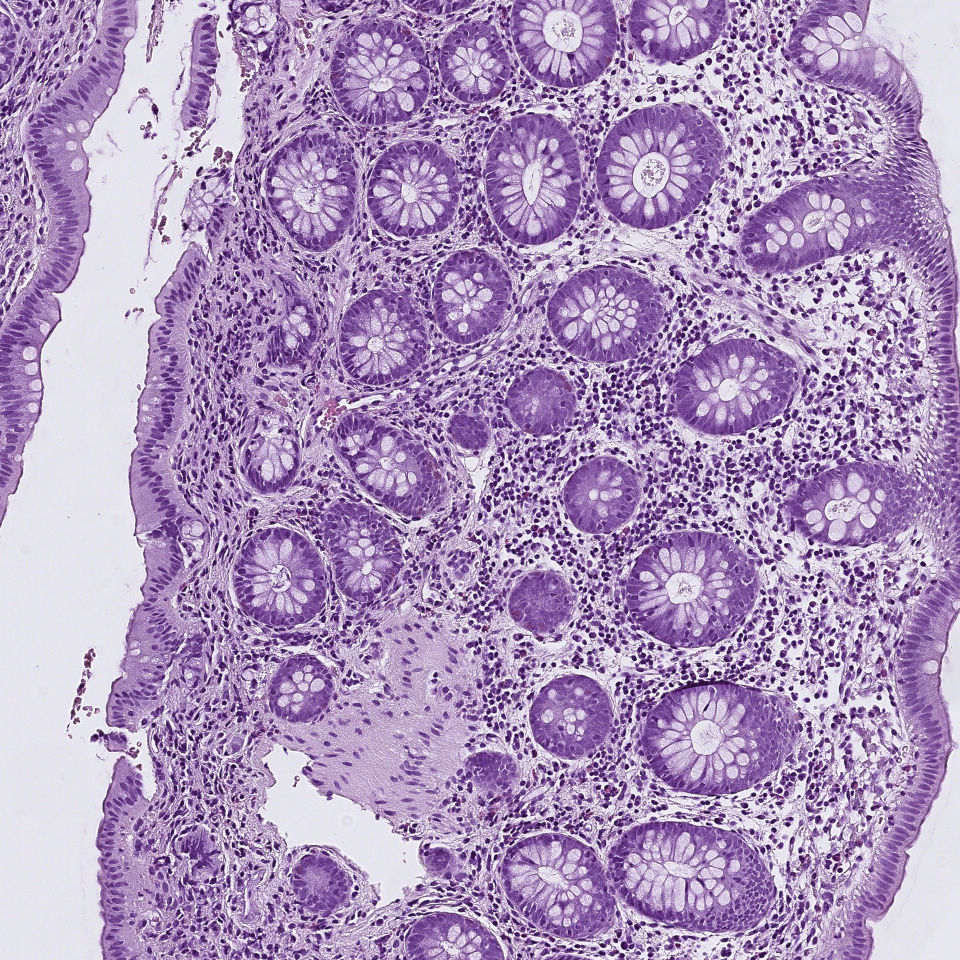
Colonic mucosa, H&E; the field is about 0.9 mm wide.
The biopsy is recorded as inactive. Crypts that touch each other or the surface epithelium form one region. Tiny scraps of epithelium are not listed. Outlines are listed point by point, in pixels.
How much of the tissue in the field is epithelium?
About 40%.
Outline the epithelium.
0,11 0,88 12,67 18,47 17,30
139,0 105,0 89,57 26,126 27,155 47,200 49,228 37,270 0,334 0,524 42,412 41,356 61,317 57,295 72,283 86,246 90,160 83,141 119,88 125,49 138,27
211,14 197,20 191,33 189,84 180,115 181,126 186,130 201,127 209,113 220,55 217,23
232,0 230,21 234,29 261,56 271,57 278,44 288,35 287,24 265,0
391,20 366,21 356,26 333,51 330,64 333,92 344,112 363,126 379,127 408,121 423,106 431,87 428,60 420,41 409,29
402,0 418,11 435,15 467,9 478,0
481,22 461,25 443,42 439,57 444,85 456,98 469,104 485,103 497,97 511,73 511,63 500,37 492,27
529,113 495,135 484,177 501,230 513,242 539,246 557,239 573,222 581,201 582,166 567,127 551,114; excluding 538,162 541,166 539,189 534,202 530,204 525,194 523,179 526,169
515,1 513,41 535,78 575,89 604,73 620,37 612,0; excluding 551,12 563,11 572,13 578,18 581,26 581,40 573,50 560,51 547,41 544,28 547,16
688,106 638,109 603,143 596,164 598,189 607,210 628,226 648,231 670,226 708,195 725,142 708,116; excluding 655,153 665,159 668,165 668,177 658,191 648,196 635,186 634,172 641,159
629,30 638,50 647,57 663,63 690,60 709,50 718,40 729,17 727,0 633,0
814,0 790,37 791,61 817,82 854,89 889,124 887,147 867,175 813,179 766,204 748,221 739,249 756,273 782,275 865,245 894,248 929,297 924,336 933,375 931,421 917,456 899,469 841,463 804,483 787,506 790,522 810,541 861,548 919,528 943,561 912,611 897,654 897,691 917,748 916,778 845,905 842,936 827,959 870,959 874,937 868,922 879,922 901,889 907,851 938,798 955,747 941,673 959,614 959,276 936,167 920,131 923,99 915,80 866,33 871,0
226,167 208,171 216,190 205,220 207,246 190,249 178,262 155,299 159,318 148,331 146,387 138,401 137,446 128,474 136,519 134,533 144,555 146,578 141,587 142,600 128,625 121,664 124,674 112,684 106,705 110,731 103,739 109,751 125,751 128,740 124,731 134,732 163,694 174,686 194,686 206,670 205,639 182,624 174,611 173,597 184,575 186,556 193,553 197,541 206,541 209,533 177,491 170,455 184,423 189,397 186,316 210,275 211,256 233,211 231,172
326,132 304,134 286,144 270,161 264,180 274,216 298,245 316,253 344,234 358,198 354,153
406,140 386,151 375,165 367,203 384,230 401,238 420,238 448,227 462,186 444,149 429,141
481,249 454,254 434,280 436,321 447,338 463,345 479,341 497,328 511,294 507,270
297,291 286,296 283,313 270,328 265,361 278,369 302,365 310,357 319,335 319,324 311,302
404,292 371,291 346,311 339,330 339,356 358,383 377,387 404,379 426,359 427,330
541,367 512,384 506,405 523,430 547,436 557,432 572,417 577,401 571,383 563,374
598,266 578,272 556,292 547,308 547,321 569,352 611,364 648,345 659,330 665,307 648,279 623,268
791,357 748,338 708,346 676,373 673,400 678,415 693,429 715,437 736,436 772,419 793,395 796,376
273,409 257,416 243,455 243,472 248,483 265,495 289,487 302,462 298,429
337,503 323,524 337,585 349,598 367,603 388,590 402,567 403,550 382,515 362,504
328,433 364,491 395,513 417,520 445,504 449,491 436,462 409,436 359,411 344,415
456,415 451,420 449,433 453,441 464,449 472,452 486,448 491,434 482,417 466,412
609,456 580,467 563,490 568,517 588,534 605,534 625,524 642,495 631,468
271,528 256,534 239,553 231,574 233,591 250,617 291,628 308,622 321,609 327,594 325,568 306,538 286,528
552,570 527,575 515,587 509,600 509,612 514,621 536,634 553,632 566,623 575,603 567,583
672,533 638,557 624,582 627,607 643,630 666,644 718,643 754,606 761,584 755,564 724,536; excluding 698,577 701,587 695,599 682,603 674,603 667,593 666,584 673,575 685,573
121,756 113,767 96,837 103,920 100,944 103,959 146,959 132,937 127,894 131,881 127,838 131,820 145,805 142,776
308,654 291,657 279,668 268,687 271,709 277,717 292,724 317,717 328,706 335,688 329,668
471,758 468,772 477,787 484,792 508,792 518,782 518,766 507,753 483,751
581,674 566,674 543,687 529,713 536,742 567,760 600,745 613,721 612,702 605,689
641,734 646,761 666,785 716,797 747,790 779,769 800,739 802,720 773,697 739,684 697,681 666,695; excluding 701,721 710,721 714,723 721,734 721,740 718,746 710,754 698,753 693,747 691,731 697,723
182,835 175,842 175,848 180,857 189,861 193,870 200,876 207,877 216,874 221,867 222,858 220,850 212,837 206,831 200,829 191,830
308,855 292,870 292,889 300,903 311,912 331,914 349,898 350,878 332,859
429,849 423,857 423,867 432,875 447,876 452,871 456,859 455,855 451,850 443,846
507,852 500,868 502,885 524,917 566,940 610,928 615,905 603,866 591,848 574,837 546,833 526,838
609,854 614,885 628,906 690,932 750,930 769,914 778,891 760,855 721,828 651,821 627,831
407,939 409,959 505,959 499,942 486,926 458,913 425,916